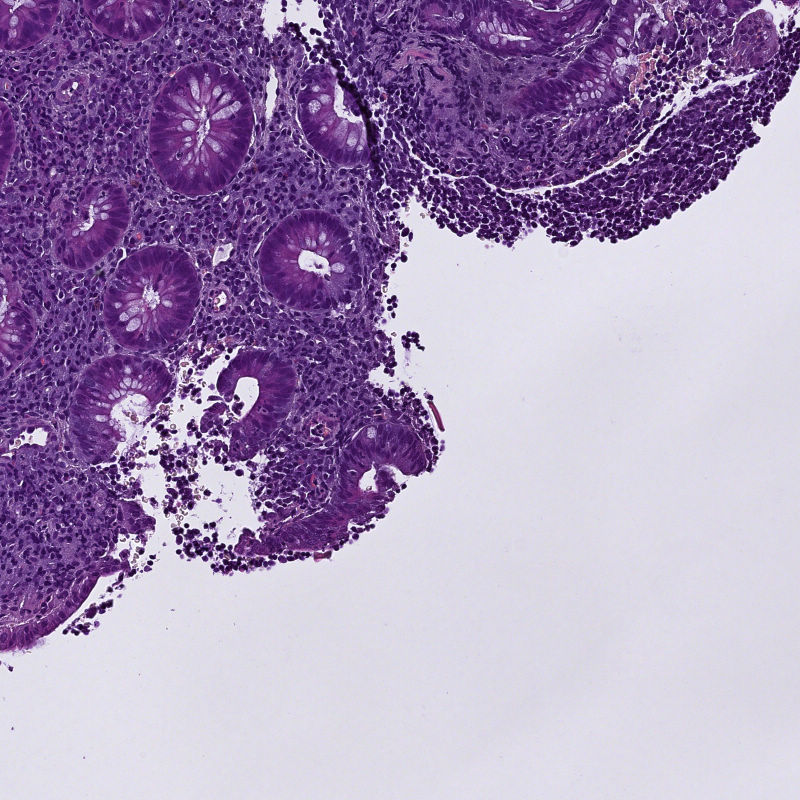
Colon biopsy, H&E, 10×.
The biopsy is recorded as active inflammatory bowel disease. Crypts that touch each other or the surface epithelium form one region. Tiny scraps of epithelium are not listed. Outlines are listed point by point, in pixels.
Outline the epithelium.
0,103 0,187 15,145 15,126 9,110
0,47 15,51 43,39 52,28 61,0 0,0
84,0 95,25 128,43 157,31 171,9 171,0
211,63 189,66 163,89 149,131 150,154 171,188 191,196 213,192 233,179 254,124 241,81
308,71 298,95 299,119 308,141 341,165 377,165 380,157 374,127 368,121 353,122 339,113 336,76 328,68 317,66
417,11 421,29 466,39 503,58 552,53 605,19 601,35 564,74 529,85 511,101 528,119 568,117 563,147 597,133 629,94 641,56 672,47 677,26 665,24 653,8 657,0 425,0
688,0 693,11 724,23 738,22 732,47 740,66 755,69 773,56 778,33 766,12 755,9 759,0
114,183 94,183 63,204 54,230 54,252 68,267 81,270 93,265 126,230 131,216 129,200
177,249 150,247 137,253 110,282 104,318 112,336 129,348 150,351 176,343 193,319 201,284 191,261
300,211 261,249 263,282 292,308 314,313 339,309 362,285 361,257 340,220 321,211
0,261 1,379 24,358 34,338 35,316 17,282
163,363 117,355 97,362 85,373 70,418 71,437 80,455 94,464 111,457 121,439 114,407 128,397 142,396 144,408 151,411 169,396 175,385
272,351 256,349 237,356 219,375 217,390 223,401 206,408 200,421 200,430 208,437 226,437 227,425 223,415 235,398 239,380 252,378 256,381 257,399 247,415 230,432 230,454 238,461 253,457 265,446 287,416 297,386 296,374 287,362
421,441 401,425 368,420 342,456 339,484 323,511 296,519 261,539 247,529 236,551 267,556 282,550 318,549 344,538 351,521 361,525 374,516 382,518 388,510 385,504 400,491 389,468 393,466 408,476 418,475 426,468
130,552 123,548 119,552 120,564 104,566 91,571 80,585 68,595 61,606 45,618 24,625 0,628 0,654 28,650 44,637 50,635 83,604 101,577 112,576 120,570 130,571
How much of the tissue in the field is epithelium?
About 30%.